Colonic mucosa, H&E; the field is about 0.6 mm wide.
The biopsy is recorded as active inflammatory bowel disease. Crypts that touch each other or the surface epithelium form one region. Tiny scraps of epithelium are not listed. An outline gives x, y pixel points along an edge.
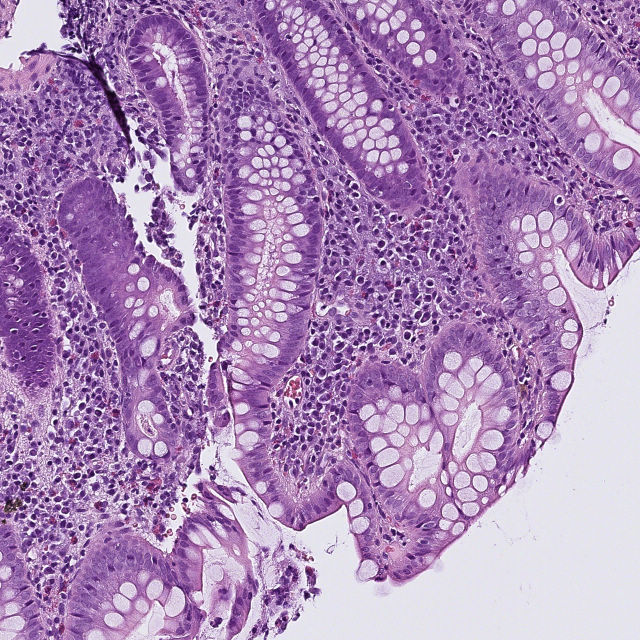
Epithelium:
153,15 136,25 126,57 157,114 175,190 189,195 204,182 213,151 207,73 195,35 176,19
231,88 220,109 228,325 206,389 215,421 233,430 236,462 257,498 279,508 278,522 298,532 344,507 349,522 366,522 352,533 360,560 394,583 411,581 528,470 537,447 517,439 514,381 498,345 460,323 434,341 420,373 376,364 357,375 353,453 409,539 390,564 376,552 370,495 352,468 334,467 298,499 270,459 269,397 304,343 324,226 305,150 268,90; excluding 369,422 374,418 384,418 393,407 401,407 405,410 415,407 418,410 419,417 414,423 409,422 406,425 409,430 405,438 405,442 409,447 407,458 411,460 418,450 428,448 434,437 439,435 441,437 439,451 441,463 434,480 426,480 415,485 412,480 414,469 411,467 395,483 385,483 383,473 386,468 378,463 378,456 384,450 390,449 392,444 388,433 382,429 370,429; excluding 465,370 472,371 472,384 470,387 466,387 464,392 466,394 472,392 475,396 483,398 479,406 480,428 472,447 479,455 489,455 494,460 492,467 483,467 478,472 471,472 469,475 468,488 476,494 472,501 476,507 473,513 467,513 464,510 464,502 460,498 457,475 462,471 464,463 459,461 453,452 457,430 462,421 462,414 457,409 449,410 443,404 443,398 448,393 448,390 442,385 442,378 449,376 459,380
212,0 250,4 320,133 371,194 399,211 423,203 426,178 405,123 320,0
335,0 361,38 418,86 445,96 467,85 448,33 420,0
443,0 487,34 564,147 630,199 628,222 595,235 582,214 533,178 492,164 472,176 484,272 541,363 539,422 553,428 575,379 584,328 570,296 559,305 550,301 543,266 554,260 545,254 560,251 577,279 600,289 639,250 639,152 613,139 585,100 593,92 639,134 639,76 559,0
0,216 0,336 12,375 30,400 39,401 54,380 54,316 37,257 19,227
84,179 65,193 58,220 117,351 126,443 141,460 158,464 175,452 179,430 157,370 175,347 172,336 195,322 196,309 184,280 138,244 112,188
245,492 213,479 201,483 200,509 184,520 170,552 110,524 75,578 65,639 126,639 174,590 183,607 165,616 158,639 196,639 205,621 225,623 229,639 240,633 260,585 232,507; excluding 204,530 206,530 214,538 219,546 230,557 232,557 244,570 243,577 237,581 233,581 227,572 223,573 222,578 217,583 211,595 210,607 207,610 204,608 204,601 201,599 198,600 196,598 197,594 203,592 205,586 205,565 207,561 207,552 215,548 203,532
0,520 0,639 48,639 17,536
Epithelium makes up about 50% of the tissue, in 9 regions, 6 cut by the border.